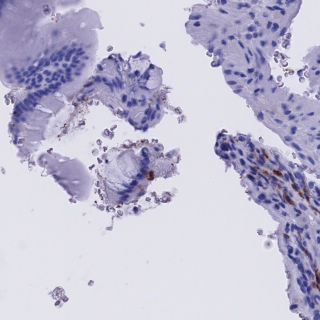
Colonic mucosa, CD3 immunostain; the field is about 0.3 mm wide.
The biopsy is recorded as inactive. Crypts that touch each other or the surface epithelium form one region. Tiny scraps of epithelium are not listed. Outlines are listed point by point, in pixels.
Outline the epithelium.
0,0 0,82 18,98 9,130 22,156 39,148 72,102 99,101 142,132 161,118 171,91 163,69 141,50 126,56 111,44 98,58 97,17 57,8 80,0
161,142 131,143 120,149 102,178 102,199 107,208 126,209 143,197 165,153
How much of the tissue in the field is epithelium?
About 35%.